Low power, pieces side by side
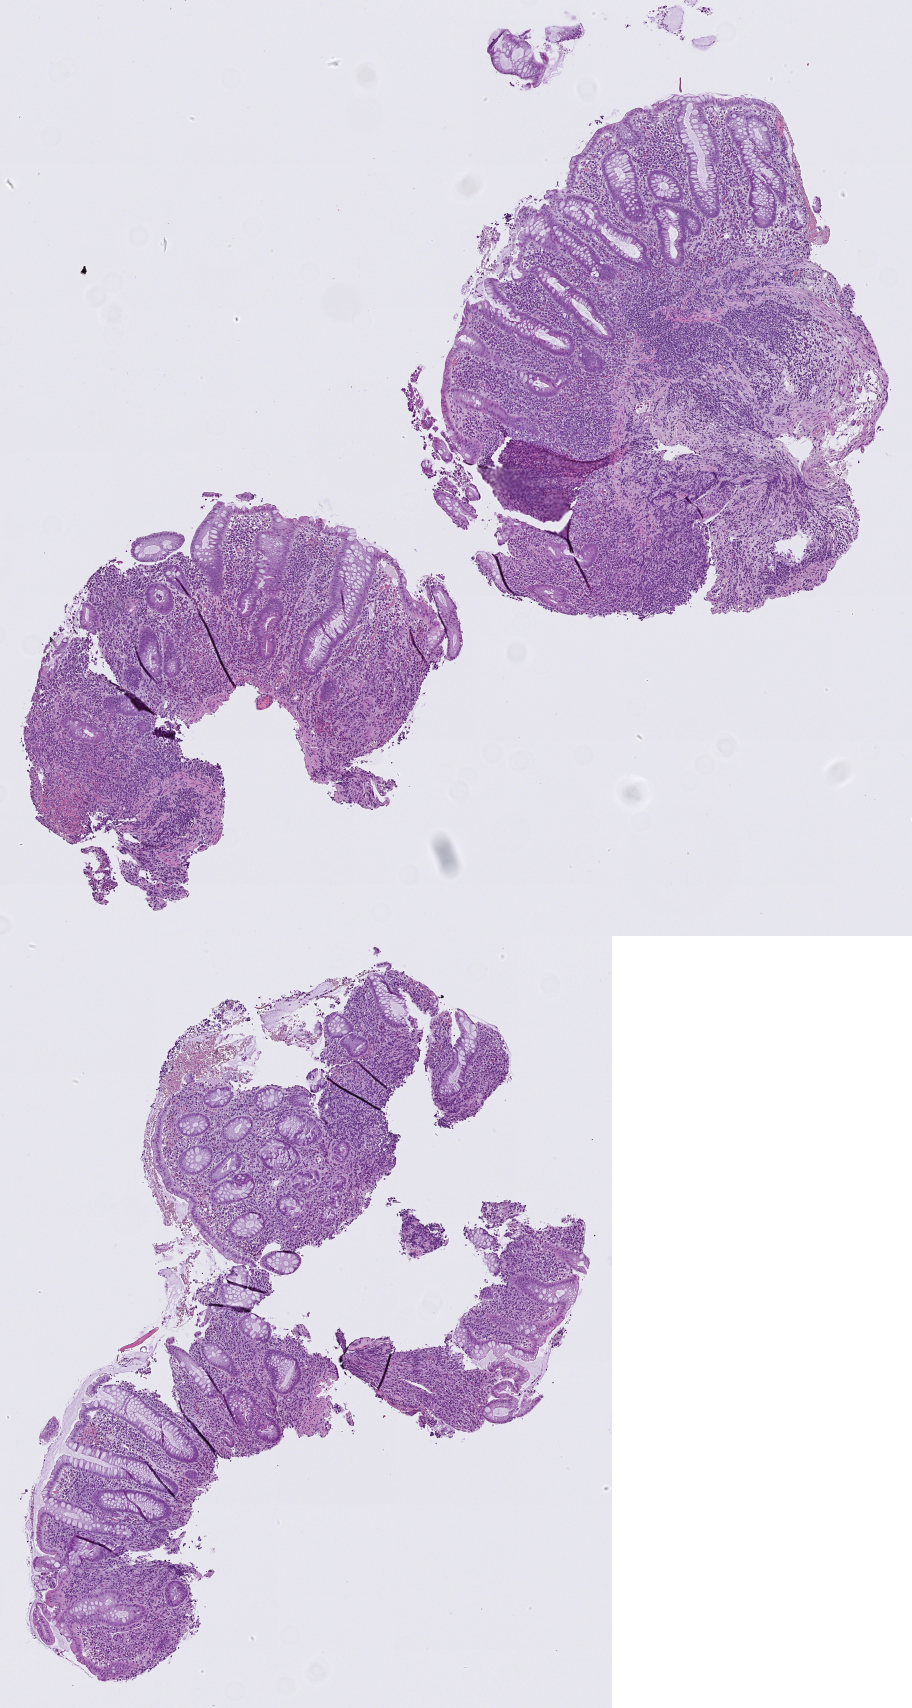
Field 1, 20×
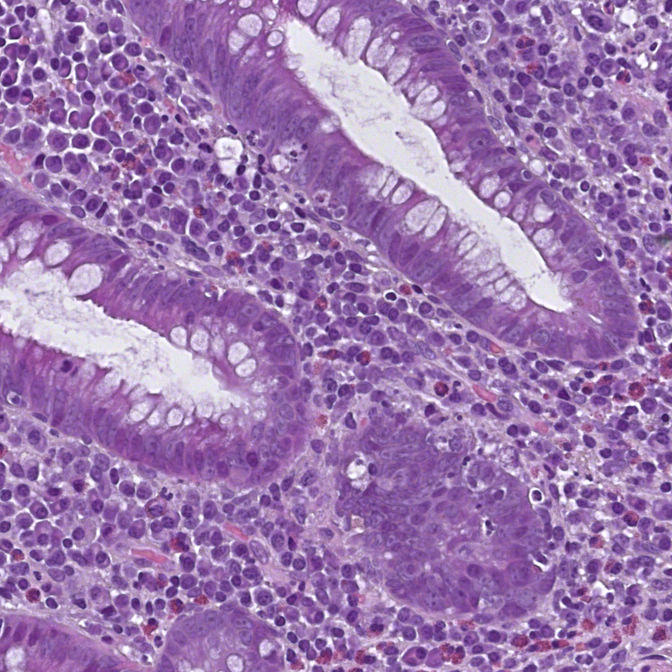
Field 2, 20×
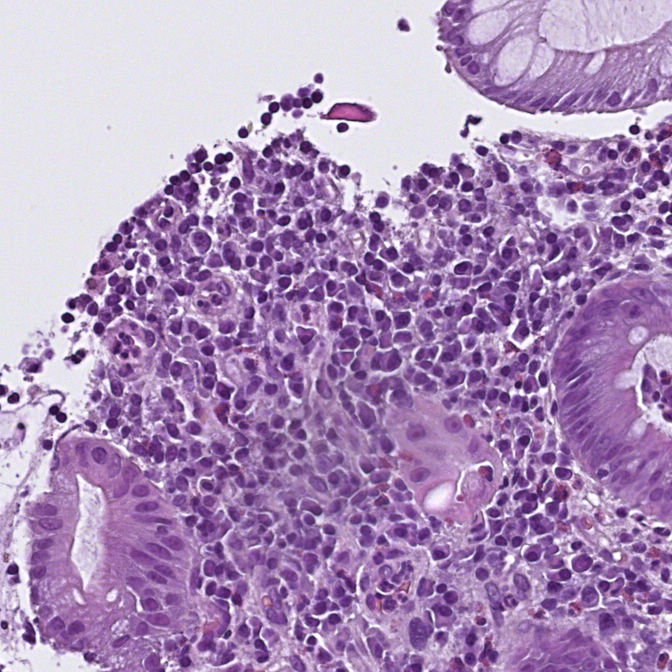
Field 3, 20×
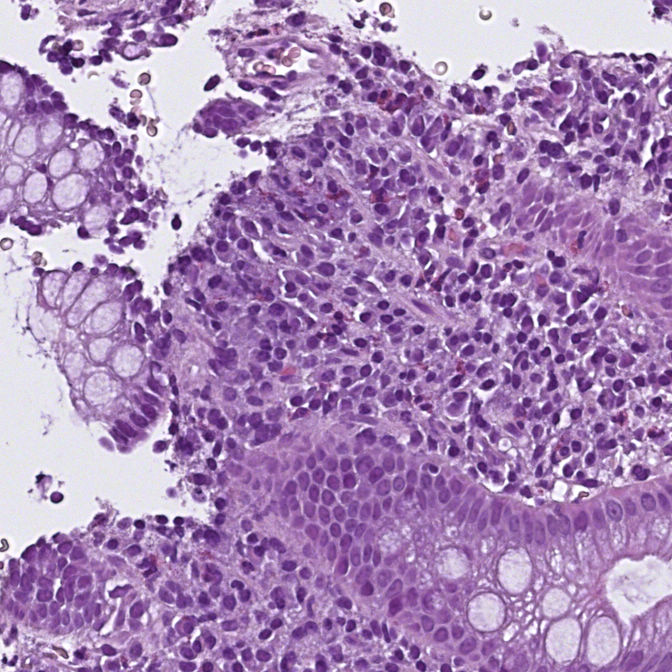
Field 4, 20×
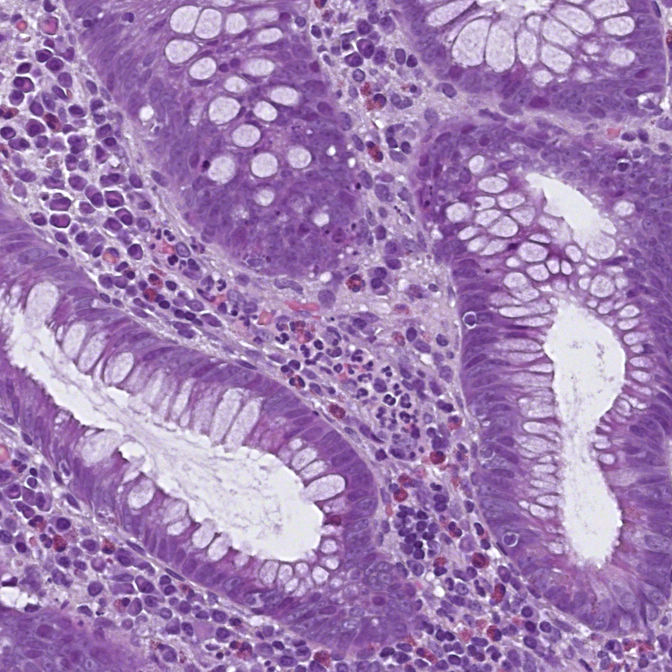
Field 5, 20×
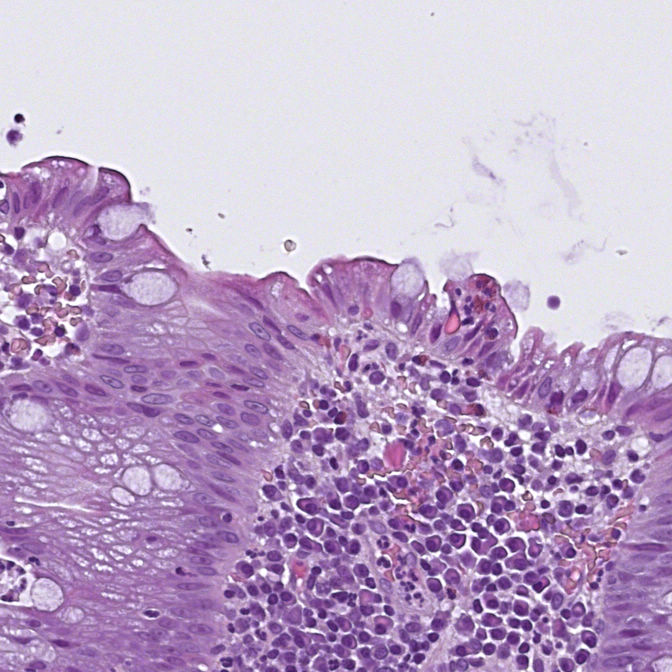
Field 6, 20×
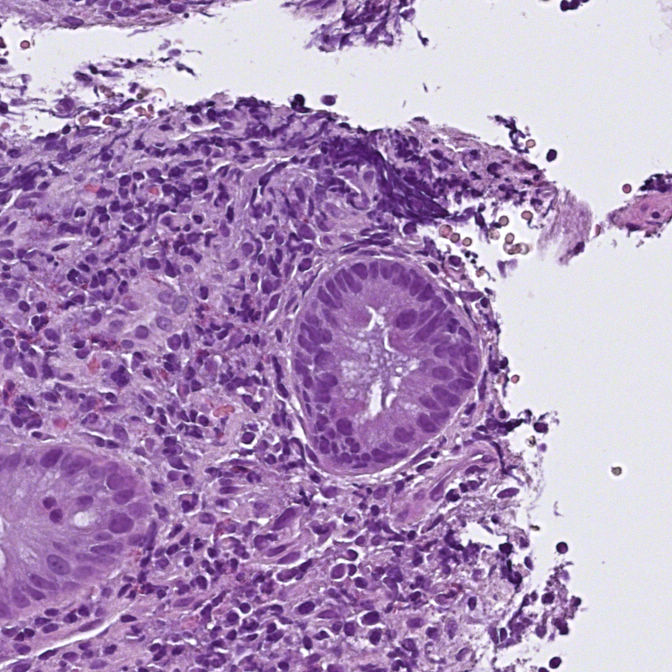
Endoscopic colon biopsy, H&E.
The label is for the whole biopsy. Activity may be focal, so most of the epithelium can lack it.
Active colitis: neutrophils are present within the epithelium.